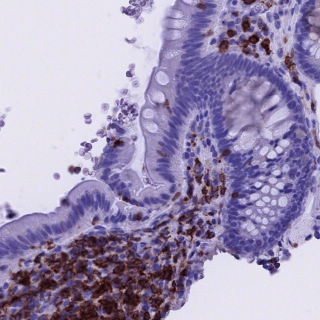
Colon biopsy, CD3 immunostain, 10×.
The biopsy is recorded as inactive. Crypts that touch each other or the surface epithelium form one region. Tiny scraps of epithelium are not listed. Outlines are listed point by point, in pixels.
Epithelium:
224,0 175,0 162,22 139,132 109,133 95,166 97,180 74,186 52,211 0,228 0,276 17,259 85,227 135,227 171,202 181,183 183,136 199,110 209,112 228,168 222,233 227,249 256,261 301,216 317,184 304,105 271,68 211,46
305,0 295,30 293,51 304,74 319,82 319,0
Epithelium makes up about 50% of the tissue, in 2 regions, 2 cut by the border.